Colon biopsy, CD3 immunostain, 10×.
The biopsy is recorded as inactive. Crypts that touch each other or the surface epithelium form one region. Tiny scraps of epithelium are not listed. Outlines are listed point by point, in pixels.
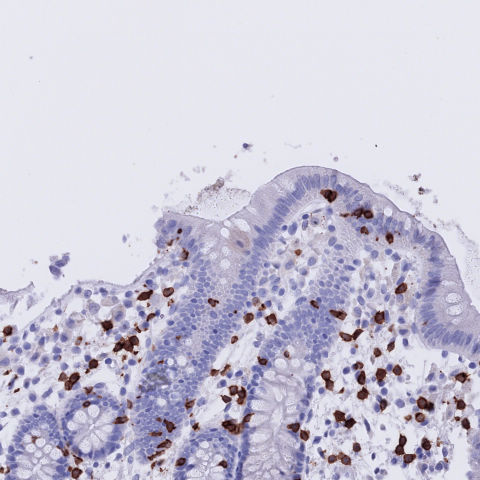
Epithelium:
(443, 237) (368, 185) (326, 167) (284, 172) (223, 221) (177, 212) (159, 219) (156, 247) (182, 258) (187, 291) (146, 355) (133, 400) (133, 446) (140, 457) (155, 462) (176, 441) (221, 351) (237, 340) (279, 235) (301, 208) (318, 201) (338, 213) (350, 241) (334, 243) (306, 297) (258, 353) (246, 386) (240, 438) (218, 421) (207, 423) (178, 454) (173, 479) (304, 479) (304, 426) (351, 305) (352, 274) (363, 247) (381, 244) (416, 254) (422, 265) (419, 337) (430, 348) (479, 364) (479, 312)
(124, 407) (98, 388) (74, 396) (61, 419) (37, 407) (22, 419) (8, 446) (5, 479) (66, 479) (73, 458) (107, 458) (121, 446) (127, 423)
(479, 420) (478, 428) (469, 433) (469, 479) (479, 479)
Epithelium makes up about 50% of the tissue, in 3 regions, 3 cut by the border.